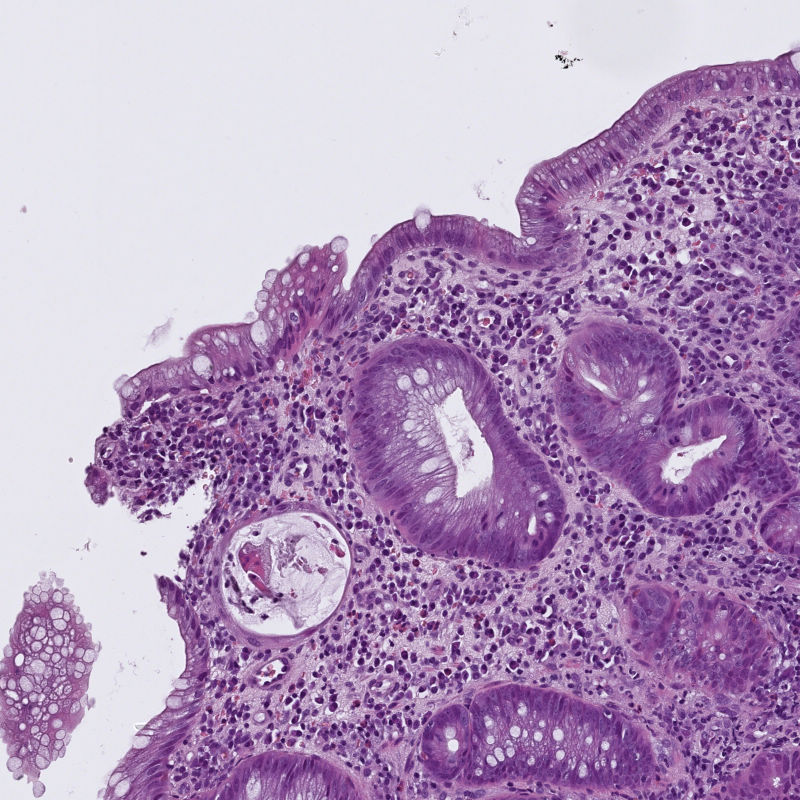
Colon biopsy, H&E, 10×.
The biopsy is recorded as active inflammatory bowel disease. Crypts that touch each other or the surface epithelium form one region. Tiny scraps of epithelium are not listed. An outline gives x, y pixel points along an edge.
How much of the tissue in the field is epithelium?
About 40%.
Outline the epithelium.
799,49 775,59 708,65 665,79 610,128 530,171 515,200 518,236 469,216 435,215 424,209 372,247 347,289 343,285 348,271 345,249 332,242 305,248 265,290 264,305 255,320 199,329 187,341 182,356 154,364 122,384 118,394 123,412 133,416 147,402 164,396 210,393 274,370 307,341 346,328 372,299 392,264 413,250 445,247 514,270 570,268 580,245 567,211 571,202 621,177 643,146 688,104 707,98 799,96
376,349 357,368 345,410 368,496 432,555 511,571 542,562 561,535 565,494 517,434 483,365 434,339; excluding 457,389 461,391 465,407 492,454 490,484 484,488 475,488 462,496 457,495 457,466 434,415 434,409
579,329 553,391 587,461 662,517 702,514 743,487 774,504 759,527 764,542 782,556 799,556 797,480 748,406 726,396 679,403 680,361 648,329 610,319; excluding 722,439 716,449 694,464 691,472 682,481 674,482 664,475 666,463 677,450
798,307 769,327 765,338 765,358 777,376 799,390
52,589 25,602 0,663 3,739 28,775 46,769 81,722 93,664 86,625
159,578 160,600 184,643 185,667 163,710 143,728 145,744 132,748 111,774 104,799 366,799 345,770 314,755 283,751 250,757 208,793 182,799 171,792 171,759 197,724 212,659 207,636 182,590
622,599 620,613 632,649 665,677 685,676 707,693 732,695 771,670 773,654 764,625 745,605 723,593 683,598 652,585 633,589
421,738 425,769 439,781 467,788 544,782 573,790 634,791 663,778 641,726 619,711 553,688 485,689 441,710
799,748 761,754 746,774 708,799 799,799